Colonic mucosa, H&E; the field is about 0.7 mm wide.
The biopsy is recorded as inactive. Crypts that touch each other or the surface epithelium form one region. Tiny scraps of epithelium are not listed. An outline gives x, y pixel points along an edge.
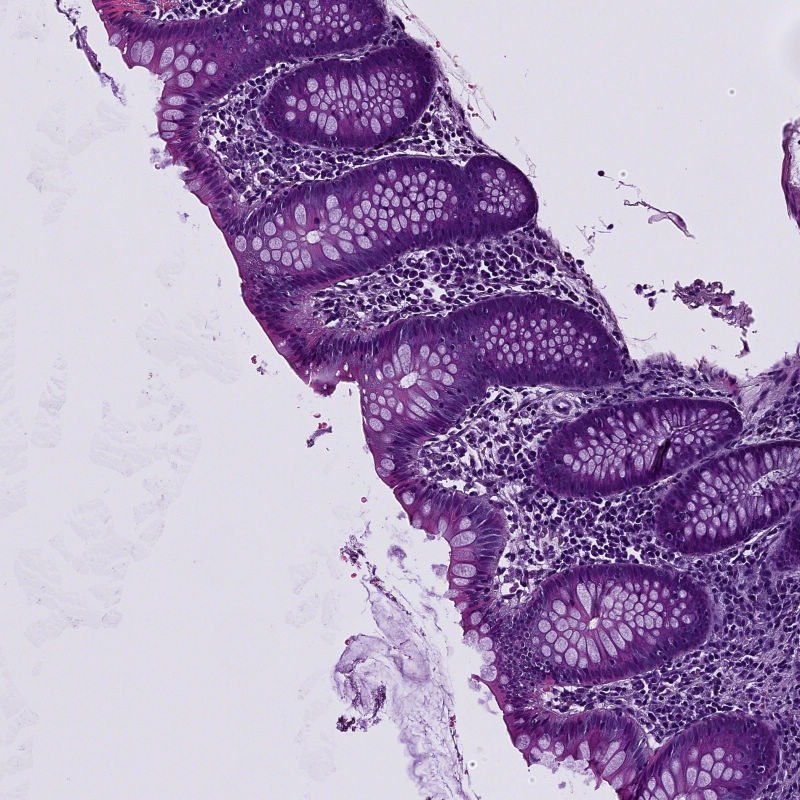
Epithelium makes up about 55% of the tissue, in 5 regions, 3 cut by the border.
Epithelium:
92,0 124,61 163,80 158,133 222,232 249,310 314,392 329,397 340,382 357,385 379,477 414,528 450,546 450,597 464,632 489,644 486,684 524,759 584,761 619,799 754,798 773,774 778,747 771,729 750,716 720,714 652,747 614,711 558,714 543,703 550,686 613,682 698,647 713,612 697,583 643,565 592,564 561,572 508,608 493,595 508,539 503,515 484,499 438,489 418,466 421,447 492,386 618,383 623,368 604,326 540,294 495,297 372,331 326,328 305,313 314,291 409,252 525,225 539,206 528,177 493,155 464,166 402,155 243,205 202,143 201,112 282,60 371,43 385,27 384,9 375,0 250,0 218,17 158,23 124,0
436,62 423,45 404,40 358,61 306,65 274,85 260,114 270,131 302,144 330,149 386,144 405,133 427,107 438,79
742,418 730,403 663,398 605,406 555,435 538,459 537,475 548,489 566,497 607,496 645,486 734,440
799,442 744,446 693,470 656,514 660,540 684,555 701,556 778,523 799,501
799,511 767,559 768,573 793,572 799,569